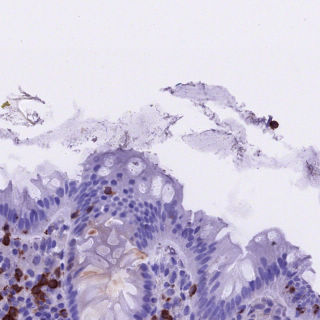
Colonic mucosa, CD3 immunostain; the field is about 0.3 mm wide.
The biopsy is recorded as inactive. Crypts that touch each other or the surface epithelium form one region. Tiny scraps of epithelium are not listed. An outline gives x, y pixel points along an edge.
Epithelium:
0,189 0,232 32,235 57,212 70,214 69,319 149,319 156,292 149,260 160,241 185,257 198,319 231,319 268,293 296,319 319,319 319,293 304,276 314,273 307,253 275,228 242,246 221,218 186,209 183,186 141,151 98,150 74,177 42,166 28,185
Epithelium makes up about 55% of the tissue, in 1 region, 1 cut by the border.